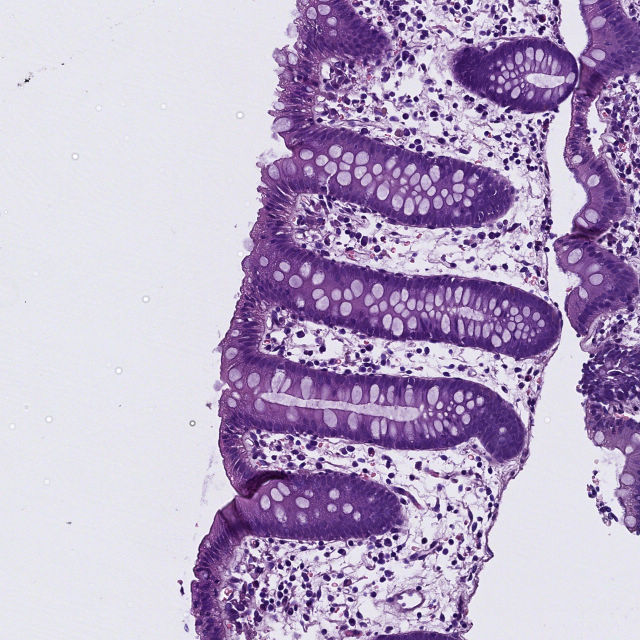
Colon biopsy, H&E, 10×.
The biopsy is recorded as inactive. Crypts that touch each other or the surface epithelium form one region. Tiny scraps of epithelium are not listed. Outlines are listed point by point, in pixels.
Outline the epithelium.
(350, 0) (299, 0) (297, 40) (277, 53) (280, 90) (274, 128) (289, 154) (261, 172) (262, 206) (251, 231) (253, 249) (243, 266) (240, 298) (218, 345) (223, 384) (218, 446) (235, 495) (215, 516) (193, 569) (192, 611) (200, 639) (228, 639) (223, 576) (248, 537) (338, 542) (377, 536) (404, 520) (398, 498) (378, 482) (340, 472) (260, 469) (249, 451) (252, 432) (340, 439) (403, 452) (441, 451) (478, 440) (497, 462) (517, 457) (526, 441) (517, 412) (482, 384) (461, 378) (337, 373) (263, 352) (272, 309) (373, 339) (456, 345) (518, 361) (550, 349) (562, 330) (560, 317) (546, 301) (519, 288) (457, 275) (409, 277) (325, 259) (296, 240) (295, 213) (308, 195) (328, 196) (399, 225) (433, 230) (479, 228) (502, 217) (515, 199) (510, 181) (489, 168) (429, 157) (316, 121) (324, 65) (344, 58) (375, 63) (390, 44)
(621, 0) (579, 0) (587, 43) (578, 57) (545, 38) (523, 37) (494, 50) (468, 46) (450, 62) (460, 85) (502, 107) (537, 114) (570, 102) (563, 155) (585, 202) (554, 251) (559, 267) (578, 281) (565, 310) (581, 335) (598, 318) (630, 305) (639, 293) (632, 268) (598, 244) (629, 202) (595, 152) (588, 126) (590, 108) (606, 85) (639, 73) (639, 24) (626, 15)
(605, 343) (581, 368) (580, 389) (592, 396) (585, 408) (585, 427) (597, 446) (617, 449) (624, 458) (618, 501) (624, 525) (638, 536) (639, 421) (614, 416) (601, 404) (639, 403) (639, 345)
(371, 639) (460, 639) (452, 635) (445, 635) (432, 631) (411, 631) (407, 633) (382, 634)
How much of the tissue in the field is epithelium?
About 50%.